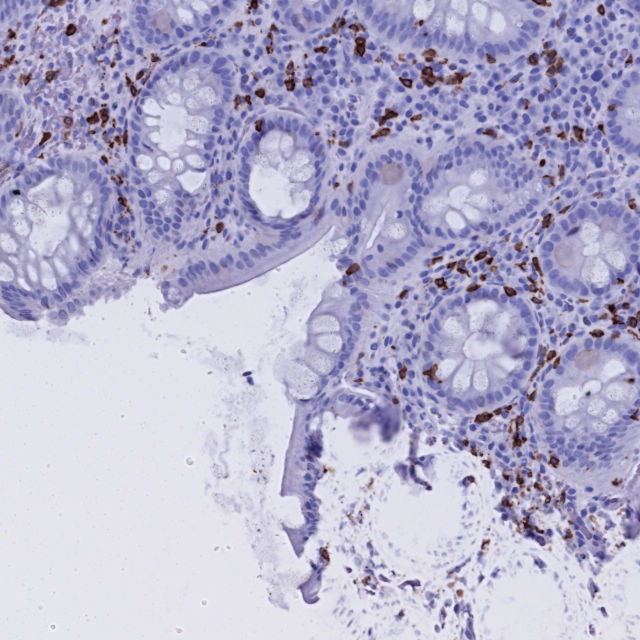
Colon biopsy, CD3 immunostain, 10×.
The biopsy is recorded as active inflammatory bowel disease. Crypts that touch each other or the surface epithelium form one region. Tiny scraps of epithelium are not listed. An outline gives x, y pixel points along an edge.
Epithelium makes up about 45% of the tissue, in 11 regions, 8 cut by the border.
Epithelium:
(0, 89) (0, 159) (8, 152) (9, 147) (23, 133) (27, 125) (26, 107) (20, 97) (10, 90)
(0, 29) (14, 22) (23, 14) (37, 8) (42, 0) (0, 0)
(218, 51) (193, 49) (167, 61) (135, 99) (131, 201) (153, 264) (182, 249) (208, 203) (218, 140) (237, 92) (233, 64)
(128, 25) (139, 43) (159, 49) (231, 16) (244, 0) (132, 0)
(512, 146) (470, 136) (434, 152) (388, 144) (374, 150) (347, 185) (330, 191) (332, 159) (319, 130) (285, 112) (269, 114) (254, 124) (237, 166) (237, 196) (252, 237) (192, 257) (158, 283) (164, 308) (177, 310) (195, 295) (263, 278) (320, 243) (329, 249) (327, 258) (340, 276) (322, 291) (305, 322) (303, 350) (290, 361) (302, 374) (295, 383) (284, 380) (294, 412) (279, 495) (298, 499) (303, 522) (283, 521) (280, 528) (296, 556) (305, 553) (323, 520) (323, 501) (315, 490) (329, 473) (321, 461) (325, 414) (347, 420) (360, 444) (376, 435) (389, 445) (402, 429) (396, 407) (332, 388) (372, 325) (384, 290) (440, 244) (522, 223) (555, 187) (551, 172); excluding (256, 166) (264, 170) (279, 172) (286, 178) (289, 203) (292, 206) (302, 204) (296, 213) (285, 217) (283, 209) (278, 209) (272, 214) (266, 214) (250, 192) (251, 177)
(273, 0) (281, 24) (301, 34) (352, 12) (386, 44) (488, 64) (529, 50) (550, 0)
(635, 69) (625, 76) (610, 97) (605, 110) (605, 128) (615, 149) (639, 159) (639, 69)
(80, 153) (47, 155) (0, 196) (0, 309) (12, 320) (62, 327) (99, 297) (83, 288) (118, 248) (114, 189); excluding (63, 214) (66, 217) (66, 222) (64, 224) (56, 224) (51, 231) (53, 236) (43, 241) (42, 250) (39, 251) (32, 245) (31, 241) (34, 230) (37, 228) (42, 231) (46, 227) (46, 216) (50, 215) (53, 217) (56, 214)
(638, 217) (626, 206) (606, 200) (583, 203) (562, 218) (539, 250) (550, 286) (578, 299) (603, 298) (622, 287) (639, 266)
(510, 290) (472, 287) (447, 300) (427, 325) (421, 373) (451, 412) (474, 414) (505, 404) (534, 368) (538, 321) (529, 303)
(618, 336) (573, 342) (550, 366) (537, 398) (540, 440) (579, 480) (621, 473) (639, 443) (639, 348)